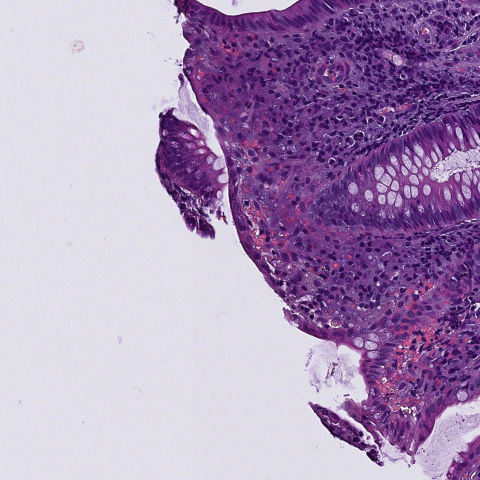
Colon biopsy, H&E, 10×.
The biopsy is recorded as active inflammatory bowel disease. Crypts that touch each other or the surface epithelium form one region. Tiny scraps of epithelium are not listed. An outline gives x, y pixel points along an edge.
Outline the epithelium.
414,0 299,0 285,9 238,15 225,14 195,0 179,0 178,8 185,20 183,35 188,42 182,67 198,103 215,125 215,137 221,153 212,149 207,136 196,125 169,112 160,123 157,159 171,177 191,191 211,212 219,215 224,198 228,198 229,214 244,253 265,282 280,296 286,293 262,258 233,189 238,173 231,142 196,78 196,49 204,39 203,29 210,26 224,32 295,33 315,28 327,18 352,7
479,103 357,162 318,196 312,219 353,234 396,234 479,217
184,215 183,222 190,232 195,233 202,239 213,239 215,237 215,229 204,217 191,212 187,212
479,244 470,245 433,289 408,305 365,322 328,328 302,319 290,309 283,310 288,322 303,333 333,343 337,349 343,346 359,356 366,397 359,403 352,402 348,411 371,434 385,438 401,451 417,451 450,407 479,399 477,372 454,378 432,394 417,413 393,410 390,406 390,384 402,349 411,338 430,328 447,308 457,305 468,291 479,288
312,406 315,414 331,435 355,448 366,452 369,458 373,461 378,460 379,454 377,449 364,440 364,434 346,419 342,418 328,408 318,404 314,404
479,436 468,443 465,450 458,454 449,466 445,479 464,479 468,469 479,460
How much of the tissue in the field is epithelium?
About 35%.